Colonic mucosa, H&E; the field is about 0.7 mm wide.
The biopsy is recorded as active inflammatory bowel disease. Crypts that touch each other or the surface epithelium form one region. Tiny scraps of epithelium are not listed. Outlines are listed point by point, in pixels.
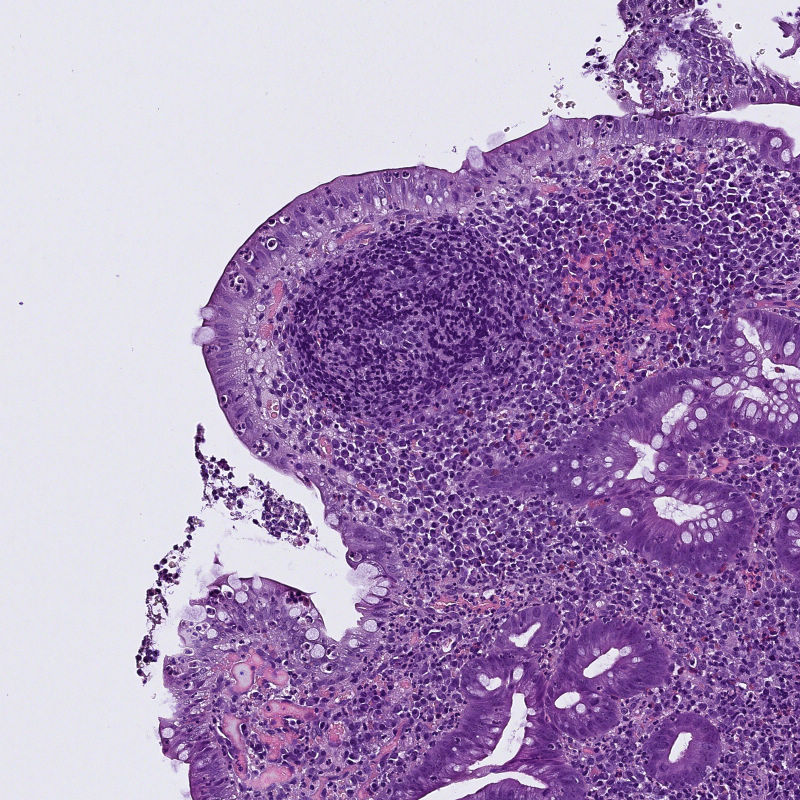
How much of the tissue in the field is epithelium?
About 35%.
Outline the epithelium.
705,0 618,3 616,9 628,35 615,54 614,69 607,74 613,84 609,96 627,113 625,116 553,118 540,129 468,156 456,171 417,166 338,177 284,207 227,265 199,312 199,346 218,403 235,435 255,459 293,476 308,490 318,491 323,521 340,535 349,565 371,565 378,573 375,585 355,604 362,614 357,626 347,628 339,641 326,635 310,593 268,577 234,578 232,573 215,571 206,595 189,600 186,616 177,626 183,651 163,659 164,684 175,698 175,712 171,718 158,719 158,735 164,754 188,765 193,799 268,799 242,787 230,775 222,744 211,725 209,690 233,643 261,637 280,645 309,670 343,676 380,638 399,591 398,561 389,544 375,530 356,522 325,471 286,444 251,397 244,367 244,329 259,287 296,248 329,225 388,208 426,213 456,209 585,140 634,145 666,140 691,144 738,140 781,170 799,171 795,141 783,130 710,116 749,105 799,107 799,85 769,69 763,71 755,63 738,62 731,43 717,35 717,25 701,9; excluding 671,52 680,57 680,63 678,66 679,74 677,77 678,81 673,87 669,86 663,90 662,86 664,82 664,75 657,67 657,63 662,54
799,7 794,14 797,20 795,23 790,23 781,19 777,21 778,27 782,32 783,36 786,38 792,37 794,39 792,47 782,54 782,56 785,58 791,57 799,51
799,322 759,308 735,315 719,364 653,376 630,407 560,453 484,470 478,490 584,506 602,531 665,568 722,571 749,547 755,516 732,487 694,476 689,456 727,428 799,444; excluding 632,440 640,444 649,446 654,451 653,456 654,468 652,470 644,468 642,471 642,475 640,477 629,479 628,475 638,461 642,459 645,455 638,448 630,444 630,441
798,500 782,512 776,532 776,550 782,565 789,572 799,578
667,650 649,628 622,617 604,618 583,628 570,642 548,685 539,653 560,618 545,605 516,612 497,632 493,648 463,670 466,708 460,724 402,783 376,799 421,799 473,777 472,766 499,743 515,694 523,697 526,718 521,743 504,768 541,786 505,778 457,799 587,799 583,783 566,762 561,737 590,739 612,729 621,700 666,681; excluding 619,652 613,663 602,672 592,677 588,677 584,674 584,671 601,656 607,654 611,649 616,649
694,713 671,715 649,735 642,749 642,763 653,780 684,789 701,782 711,771 721,739 708,720